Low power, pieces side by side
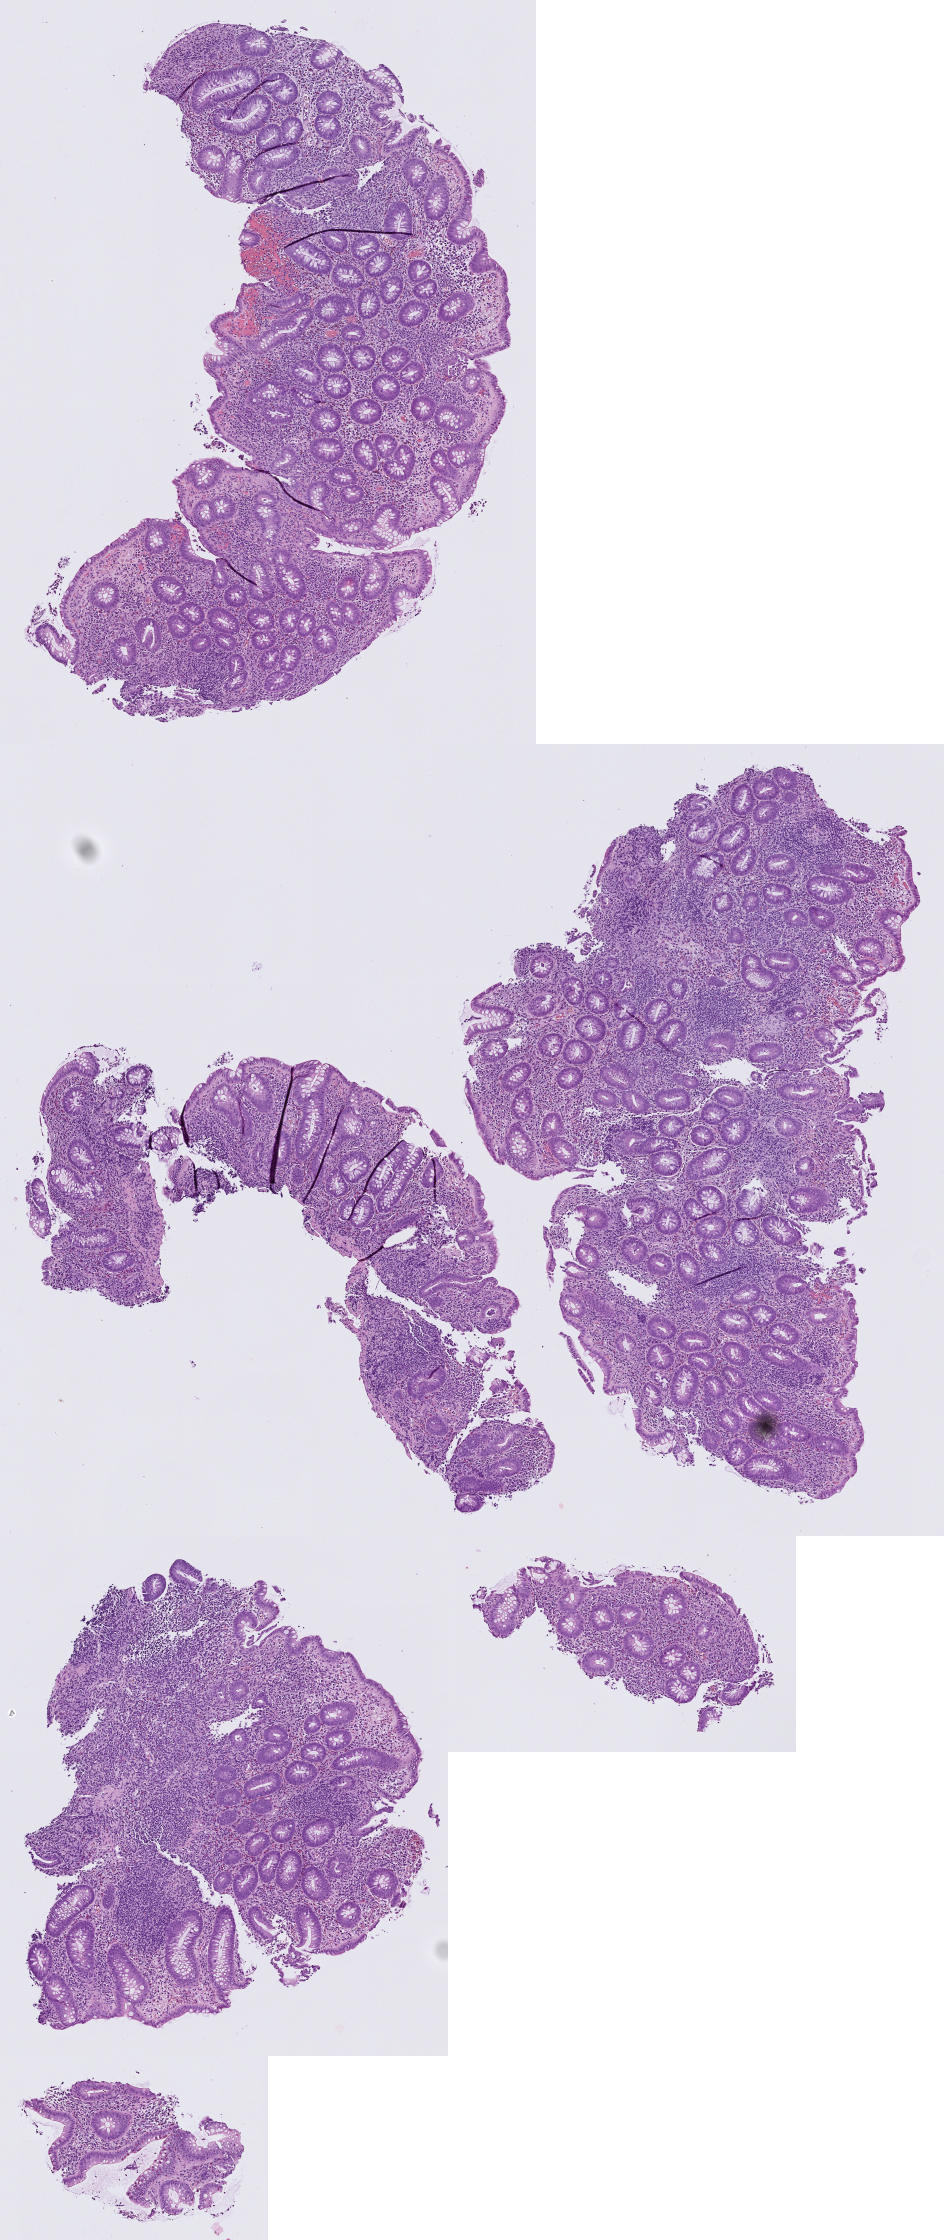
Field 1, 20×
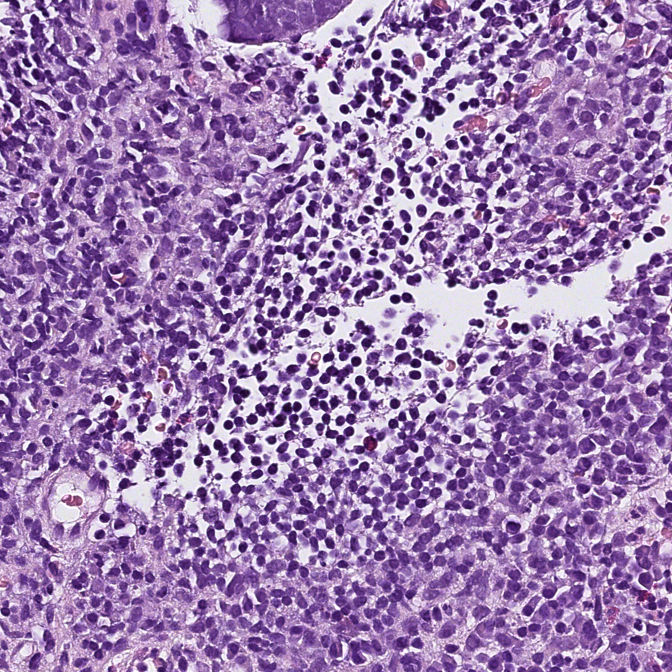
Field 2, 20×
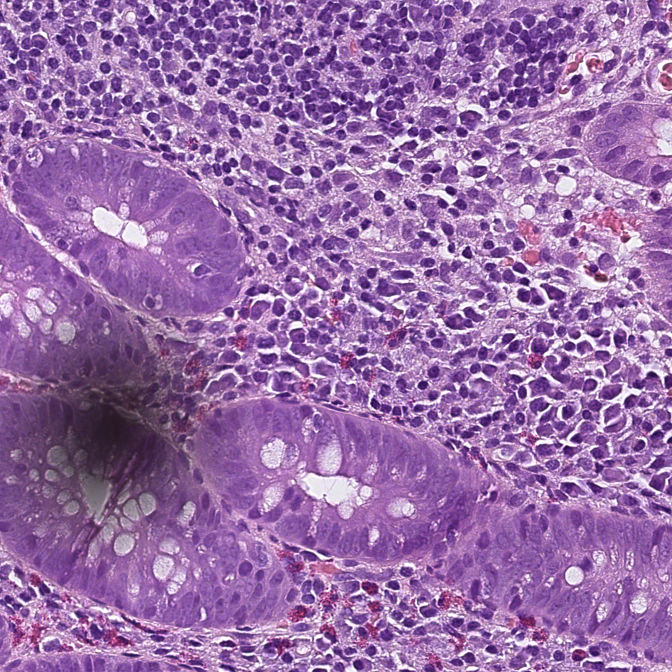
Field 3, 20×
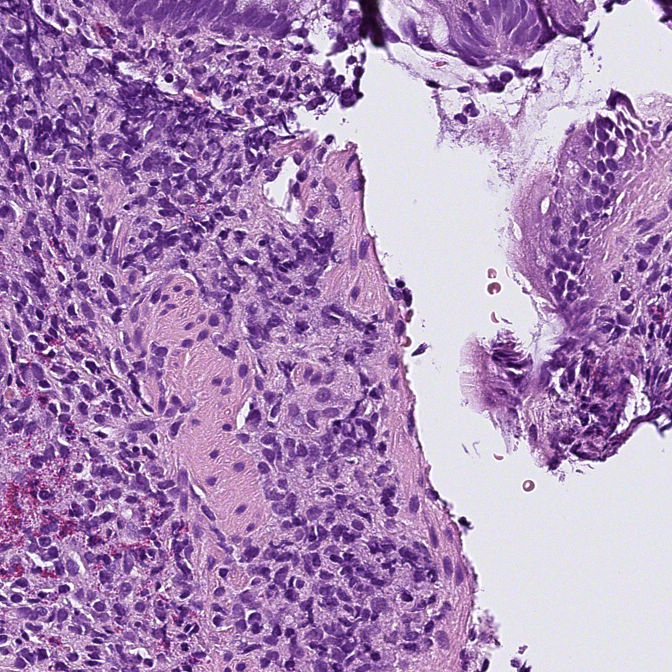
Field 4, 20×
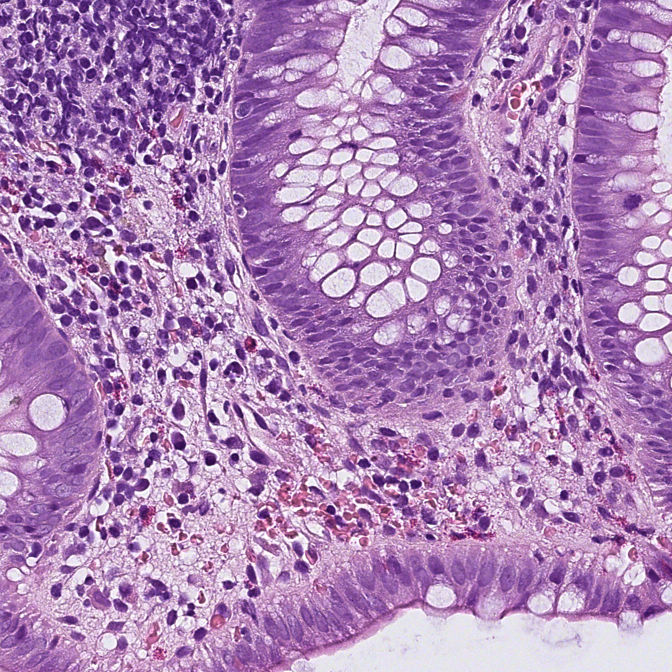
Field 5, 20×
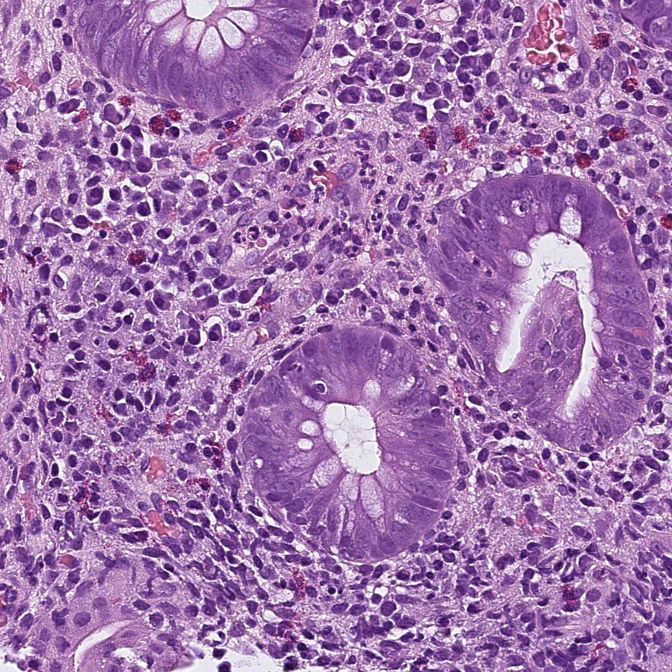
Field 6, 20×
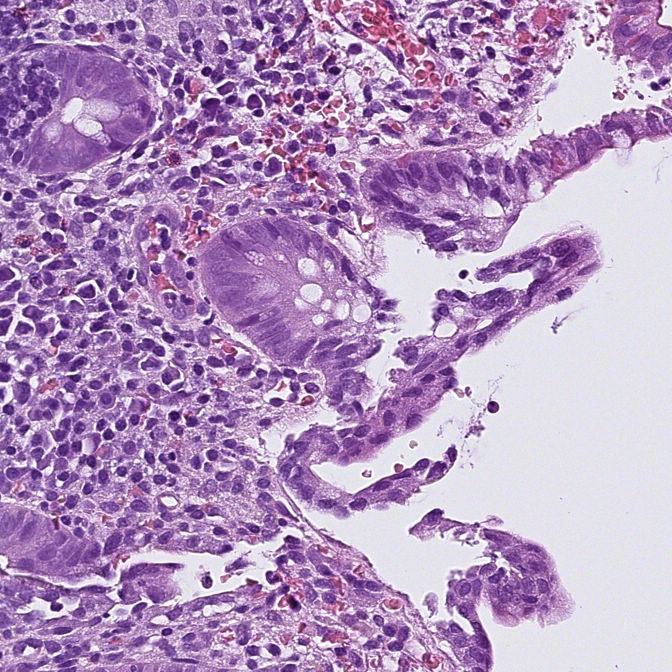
Colon biopsy, hematoxylin and eosin, low and high power.
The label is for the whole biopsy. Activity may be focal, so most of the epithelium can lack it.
Inflammatory bowel disease, active.